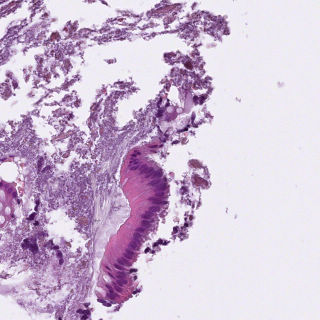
Colonic mucosa, H&E; the field is about 0.3 mm wide.
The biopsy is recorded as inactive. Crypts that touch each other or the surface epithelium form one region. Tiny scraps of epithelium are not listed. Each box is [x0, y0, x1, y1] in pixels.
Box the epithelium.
[155, 95, 182, 122]
[0, 180, 19, 228]
[94, 136, 170, 309]
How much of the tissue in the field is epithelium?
About 15%.